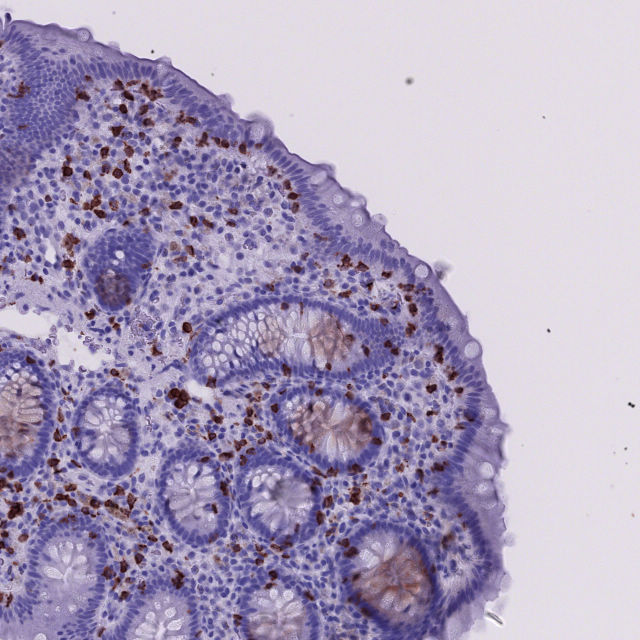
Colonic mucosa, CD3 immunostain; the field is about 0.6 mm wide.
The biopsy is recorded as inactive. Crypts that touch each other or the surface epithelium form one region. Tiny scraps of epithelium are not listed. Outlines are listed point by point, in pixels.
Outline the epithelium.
0,16 0,51 17,75 0,137 0,256 20,176 44,150 76,131 94,91 129,85 168,106 205,142 261,164 280,180 317,258 356,263 402,290 409,303 405,321 361,316 293,294 230,305 200,327 187,357 193,377 210,388 267,375 346,381 413,347 433,358 457,393 458,435 429,470 429,489 468,531 469,569 445,591 417,533 396,521 367,520 343,542 339,576 348,601 373,624 374,639 463,639 507,584 499,476 509,428 488,380 483,347 441,274 398,244 331,167 295,155 268,119 242,117 169,60 123,52 86,28
147,229 114,229 96,239 83,258 85,276 97,301 108,311 129,306 151,270 156,238
22,349 0,353 0,472 12,477 40,466 56,418 53,385
98,385 76,409 72,437 79,456 95,474 116,478 130,473 138,459 139,408 121,386
183,443 160,466 157,501 174,533 185,543 206,546 226,535 231,501 212,454 195,442
252,449 236,471 238,497 250,526 259,536 280,545 303,543 316,536 322,523 319,482 294,461 269,448
270,400 275,428 295,451 332,474 359,471 383,446 384,428 378,415 349,392 327,385 294,385
0,592 0,639 204,639 196,590 164,573 139,585 115,626 102,625 108,530 88,514 67,513 41,529 26,552 22,588
236,601 235,623 241,639 321,639 322,622 312,596 299,577 281,567 260,571
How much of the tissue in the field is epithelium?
About 50%.